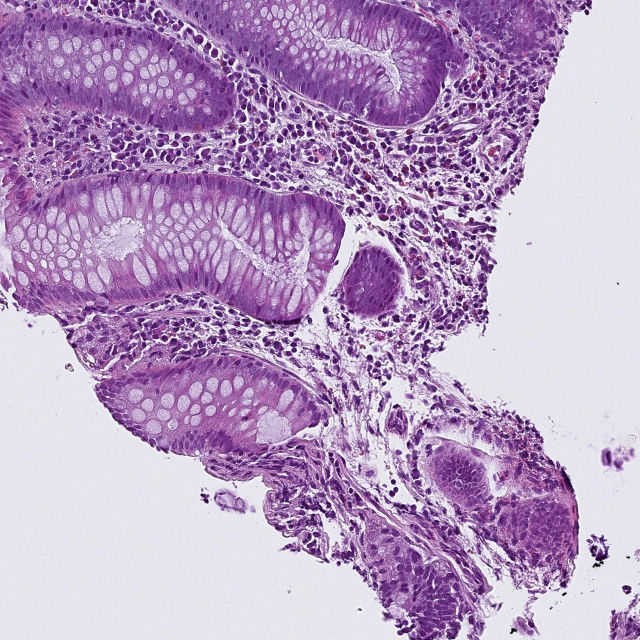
Colon biopsy, H&E, 10×.
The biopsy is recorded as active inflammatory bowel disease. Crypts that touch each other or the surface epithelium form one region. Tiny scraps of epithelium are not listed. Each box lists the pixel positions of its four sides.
Epithelium:
left=0, top=4, right=346, bottom=328
left=162, top=0, right=466, bottom=128
left=425, top=0, right=554, bottom=54
left=344, top=246, right=403, bottom=318
left=98, top=354, right=324, bottom=458
left=430, top=441, right=489, bottom=510
left=503, top=499, right=574, bottom=552
left=366, top=518, right=462, bottom=639
Epithelium makes up about 45% of the tissue, in 8 regions, 4 cut by the border.